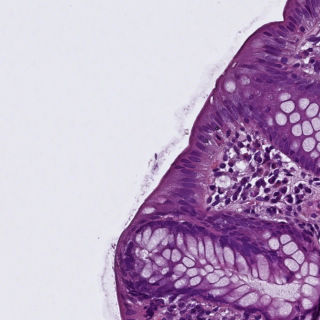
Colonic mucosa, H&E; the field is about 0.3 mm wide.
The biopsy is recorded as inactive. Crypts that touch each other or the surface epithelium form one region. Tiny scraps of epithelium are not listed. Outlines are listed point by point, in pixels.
Epithelium makes up about 75% of the tissue, in 1 region, 1 cut by the border.
Epithelium:
319,0 288,0 272,31 249,37 217,80 187,147 119,239 121,319 155,319 157,298 203,301 244,319 319,319 319,245 309,233 206,209 212,165 239,128 257,130 319,177 319,79 296,62 319,24